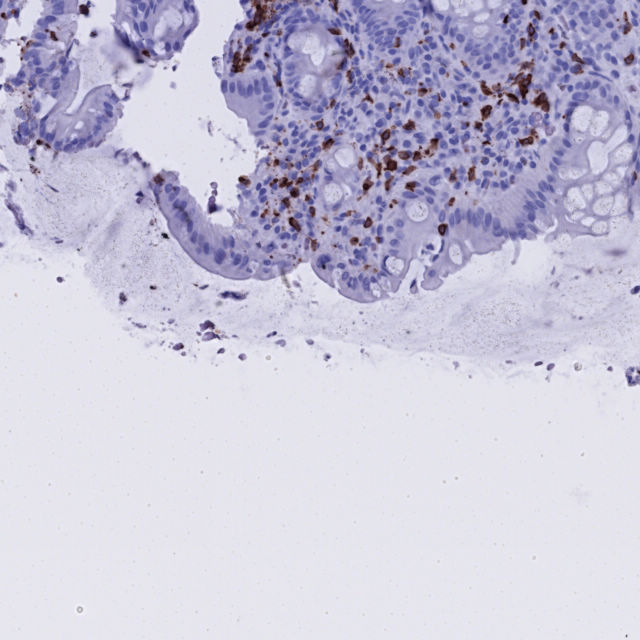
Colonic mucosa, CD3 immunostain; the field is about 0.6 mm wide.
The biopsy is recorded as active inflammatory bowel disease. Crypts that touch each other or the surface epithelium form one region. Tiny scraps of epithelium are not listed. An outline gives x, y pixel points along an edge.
Epithelium makes up about 40% of the tissue, in 9 regions, 5 cut by the border.
Epithelium:
(39, 0) (42, 11) (20, 56) (20, 68) (4, 83) (10, 94) (27, 93) (15, 111) (14, 141) (20, 148) (35, 145) (59, 156) (75, 156) (104, 145) (130, 95) (110, 83) (82, 89) (75, 18) (80, 0)
(111, 16) (116, 45) (140, 67) (170, 62) (200, 23) (195, 0) (115, 0)
(224, 77) (219, 83) (219, 91) (227, 109) (245, 121) (256, 145) (263, 147) (278, 107) (278, 95) (271, 79) (261, 73)
(297, 8) (281, 40) (284, 83) (298, 112) (324, 114) (341, 106) (353, 48) (339, 18) (316, 8)
(630, 105) (598, 78) (579, 82) (560, 132) (514, 188) (464, 202) (412, 181) (396, 201) (377, 263) (351, 268) (324, 252) (313, 272) (345, 299) (374, 305) (399, 293) (415, 264) (422, 289) (432, 292) (475, 256) (508, 244) (608, 236) (617, 220) (632, 222) (639, 211) (639, 130)
(347, 0) (367, 43) (381, 55) (402, 54) (428, 18) (472, 69) (488, 76) (516, 63) (530, 0)
(547, 0) (581, 29) (593, 34) (602, 32) (623, 8) (623, 0)
(147, 179) (146, 189) (170, 235) (208, 274) (232, 282) (269, 282) (292, 269) (281, 253) (261, 251) (240, 225) (233, 228) (213, 222) (176, 171) (162, 169)
(343, 139) (334, 140) (321, 161) (314, 193) (316, 203) (328, 215) (351, 208) (362, 195) (365, 159) (356, 146)